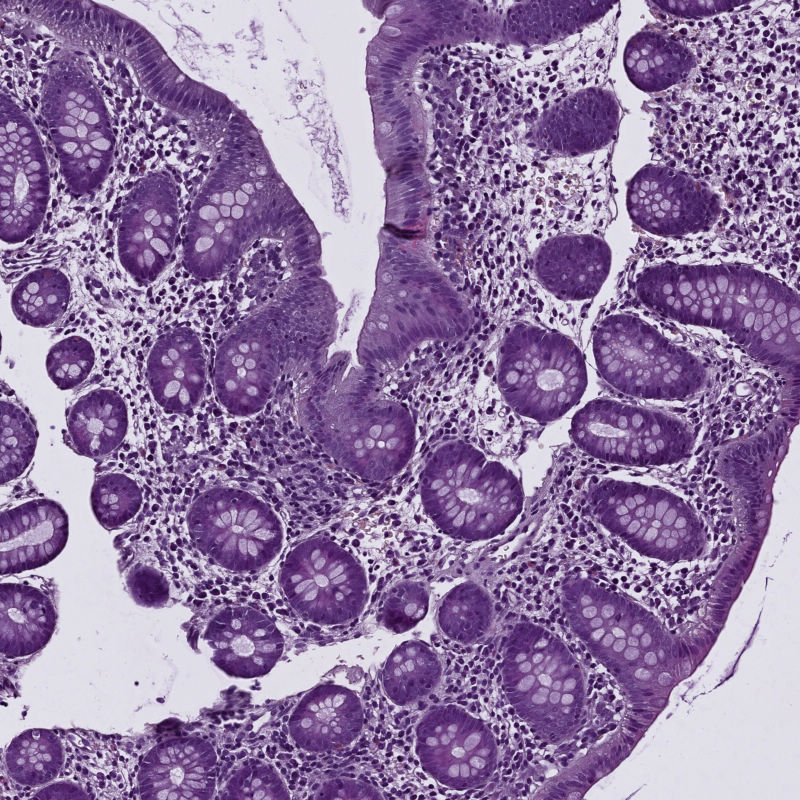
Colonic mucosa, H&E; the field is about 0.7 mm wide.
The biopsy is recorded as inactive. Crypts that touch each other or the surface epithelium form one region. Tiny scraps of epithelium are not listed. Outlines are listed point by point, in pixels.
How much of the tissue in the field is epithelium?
About 50%.
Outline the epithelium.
(0, 91) (0, 239) (17, 244) (41, 224) (51, 196) (51, 177) (35, 126)
(0, 0) (0, 14) (16, 13) (70, 44) (130, 66) (147, 95) (188, 120) (213, 150) (211, 174) (183, 239) (183, 262) (193, 275) (213, 280) (254, 240) (281, 244) (287, 277) (277, 295) (217, 352) (213, 380) (220, 402) (236, 415) (251, 415) (287, 373) (297, 381) (299, 418) (332, 457) (370, 482) (398, 474) (413, 456) (417, 431) (409, 413) (383, 397) (384, 382) (422, 343) (460, 338) (471, 322) (429, 257) (434, 194) (427, 173) (429, 125) (415, 92) (419, 59) (433, 44) (550, 45) (601, 19) (617, 0) (528, 0) (504, 12) (468, 0) (362, 0) (382, 21) (367, 48) (365, 75) (386, 204) (374, 295) (354, 354) (331, 350) (338, 300) (326, 279) (321, 236) (247, 115) (186, 74) (144, 26) (106, 5)
(66, 52) (48, 67) (42, 113) (66, 183) (87, 195) (105, 181) (117, 140) (87, 61) (78, 51)
(619, 105) (612, 93) (599, 87) (581, 90) (547, 111) (527, 137) (550, 154) (574, 157) (599, 150) (616, 134)
(627, 43) (622, 56) (624, 71) (632, 84) (648, 93) (678, 84) (696, 63) (685, 45) (661, 33) (642, 31)
(649, 0) (663, 12) (687, 20) (714, 16) (756, 0)
(160, 173) (151, 173) (126, 197) (118, 228) (120, 261) (135, 279) (143, 282) (155, 280) (167, 268) (177, 245) (180, 223) (177, 189)
(592, 235) (559, 235) (539, 249) (535, 274) (548, 291) (567, 301) (597, 295) (610, 273) (612, 254) (605, 242)
(626, 185) (629, 217) (651, 234) (679, 237) (706, 230) (721, 210) (715, 193) (666, 166) (647, 165)
(54, 268) (45, 268) (28, 274) (12, 294) (14, 313) (23, 322) (37, 328) (46, 327) (58, 320) (66, 310) (72, 295) (68, 279)
(81, 337) (70, 337) (56, 344) (46, 358) (46, 369) (51, 380) (62, 389) (80, 386) (95, 363) (96, 356) (90, 343)
(178, 328) (160, 339) (152, 350) (147, 380) (156, 401) (164, 409) (184, 414) (202, 397) (207, 373) (197, 336) (189, 328)
(520, 324) (499, 351) (500, 392) (520, 415) (542, 423) (555, 421) (578, 404) (586, 391) (589, 376) (585, 357) (565, 335)
(748, 264) (667, 263) (647, 269) (637, 281) (637, 294) (651, 310) (688, 326) (722, 331) (778, 373) (781, 400) (762, 433) (736, 441) (720, 458) (721, 477) (737, 502) (737, 543) (686, 629) (670, 633) (627, 596) (587, 580) (565, 589) (562, 608) (570, 627) (617, 680) (625, 711) (609, 738) (550, 778) (531, 799) (584, 799) (632, 754) (674, 689) (715, 646) (768, 536) (774, 485) (799, 425) (799, 295)
(596, 329) (595, 364) (615, 388) (665, 401) (684, 400) (702, 388) (707, 373) (699, 360) (637, 317) (610, 316)
(60, 504) (37, 499) (0, 513) (0, 577) (45, 566) (64, 550) (70, 520)
(0, 400) (1, 486) (16, 479) (29, 466) (36, 452) (38, 434) (21, 409)
(109, 390) (97, 390) (83, 397) (70, 412) (69, 435) (76, 450) (84, 456) (98, 458) (109, 454) (127, 433) (126, 405) (119, 395)
(122, 474) (109, 474) (100, 478) (91, 490) (91, 508) (102, 525) (112, 529) (134, 517) (143, 501) (136, 483)
(194, 503) (188, 515) (190, 535) (202, 552) (239, 573) (259, 570) (280, 551) (282, 524) (252, 494) (216, 487)
(449, 443) (433, 455) (421, 475) (425, 512) (442, 531) (457, 539) (477, 542) (502, 534) (522, 511) (525, 494) (521, 483) (461, 441)
(570, 429) (573, 441) (589, 455) (631, 467) (674, 464) (694, 446) (694, 436) (679, 420) (607, 399) (589, 402) (575, 414)
(590, 491) (590, 502) (602, 524) (641, 555) (677, 563) (702, 552) (705, 546) (702, 524) (692, 508) (672, 492) (606, 480)
(1, 583) (0, 653) (21, 657) (40, 651) (49, 642) (57, 624) (54, 604) (32, 586)
(132, 572) (128, 584) (134, 599) (151, 607) (160, 606) (166, 601) (170, 587) (160, 573) (150, 568) (137, 569)
(221, 611) (205, 632) (213, 662) (229, 676) (253, 679) (270, 672) (281, 658) (285, 644) (275, 624) (248, 607) (230, 607)
(312, 538) (288, 556) (279, 581) (302, 617) (326, 626) (345, 623) (361, 613) (367, 600) (364, 570) (332, 541)
(416, 582) (404, 581) (395, 586) (382, 610) (384, 625) (396, 634) (407, 632) (427, 616) (431, 599) (425, 588)
(473, 582) (454, 587) (437, 612) (437, 622) (443, 631) (465, 644) (483, 637) (493, 619) (493, 605) (488, 594)
(522, 620) (504, 640) (503, 690) (534, 732) (555, 744) (582, 723) (586, 682) (563, 641)
(46, 728) (24, 731) (12, 741) (6, 752) (7, 771) (15, 781) (23, 785) (35, 786) (53, 779) (62, 768) (65, 759) (63, 747) (59, 738)
(211, 745) (203, 738) (182, 733) (156, 745) (140, 763) (140, 799) (211, 799) (217, 781) (217, 757)
(221, 799) (291, 799) (275, 770) (258, 761) (250, 762) (235, 774)
(350, 689) (328, 682) (302, 699) (290, 719) (290, 733) (299, 746) (311, 752) (329, 753) (350, 744) (360, 734) (364, 713)
(420, 640) (404, 641) (395, 647) (382, 666) (383, 688) (389, 698) (401, 706) (428, 695) (442, 675) (437, 654)
(435, 708) (417, 728) (416, 749) (423, 767) (434, 779) (456, 790) (485, 783) (498, 761) (493, 734) (456, 706)
(31, 799) (90, 799) (79, 786) (70, 782) (56, 783) (41, 790)
(316, 799) (384, 799) (369, 784) (349, 779) (330, 781) (322, 788)